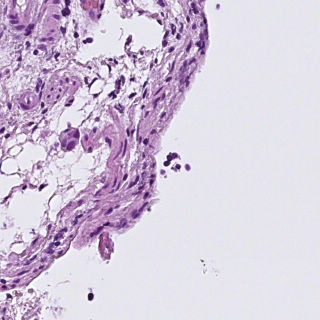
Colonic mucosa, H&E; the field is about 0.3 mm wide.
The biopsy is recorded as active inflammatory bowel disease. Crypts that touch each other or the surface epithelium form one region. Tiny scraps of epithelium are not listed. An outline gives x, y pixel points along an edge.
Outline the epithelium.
There is no epithelium in this field.